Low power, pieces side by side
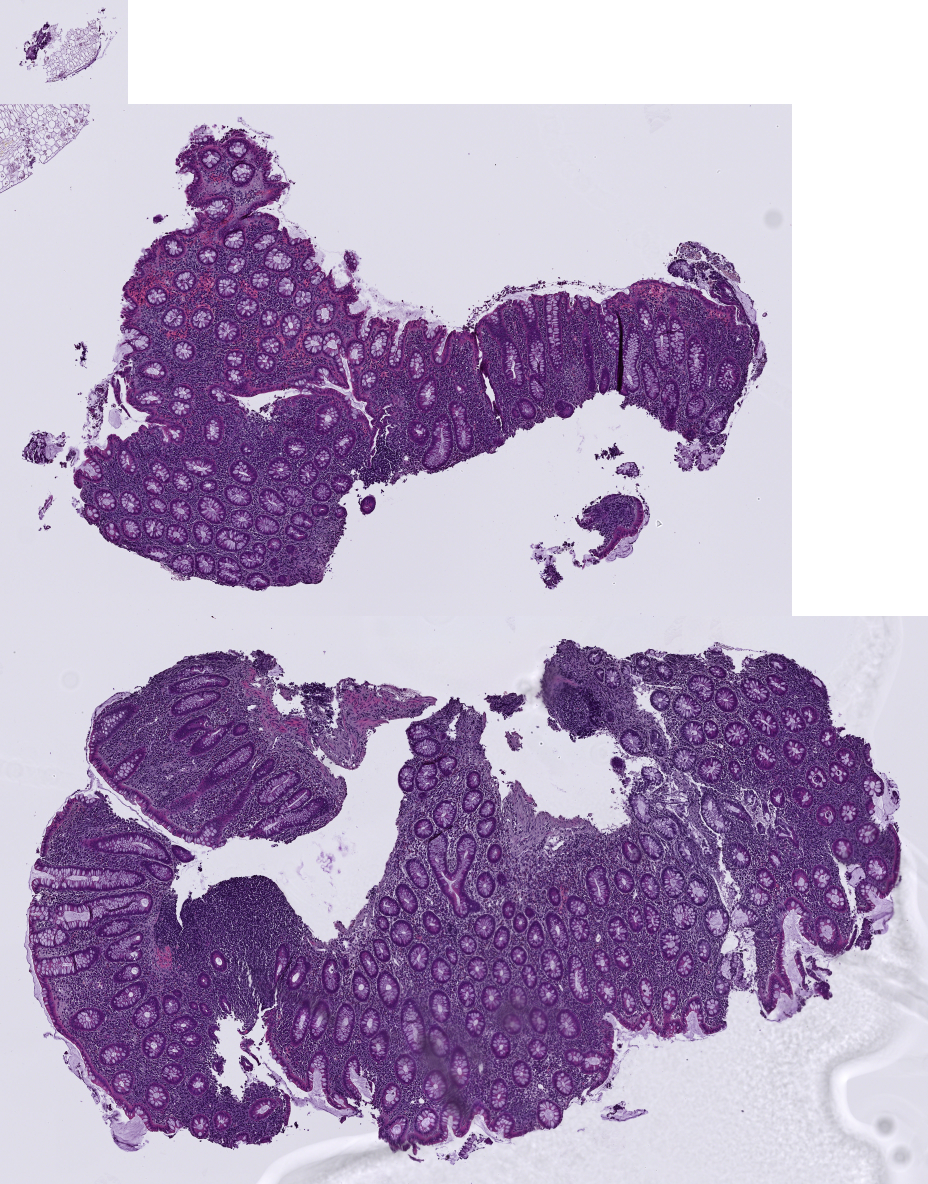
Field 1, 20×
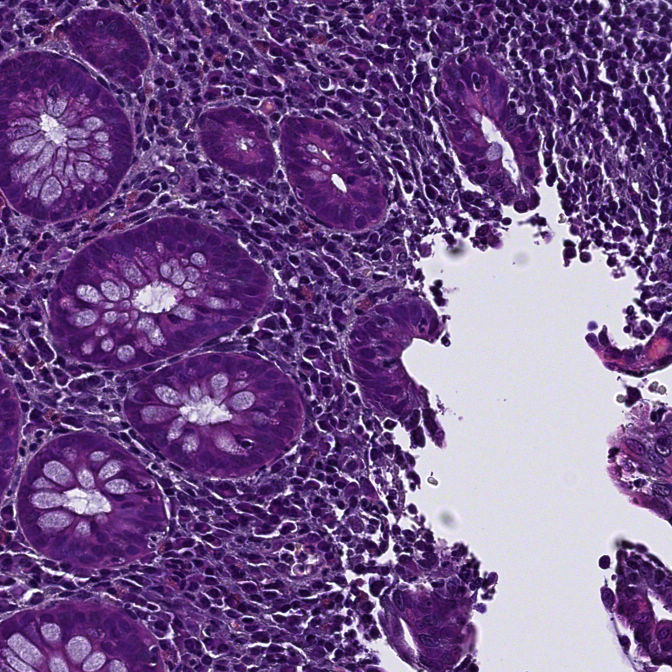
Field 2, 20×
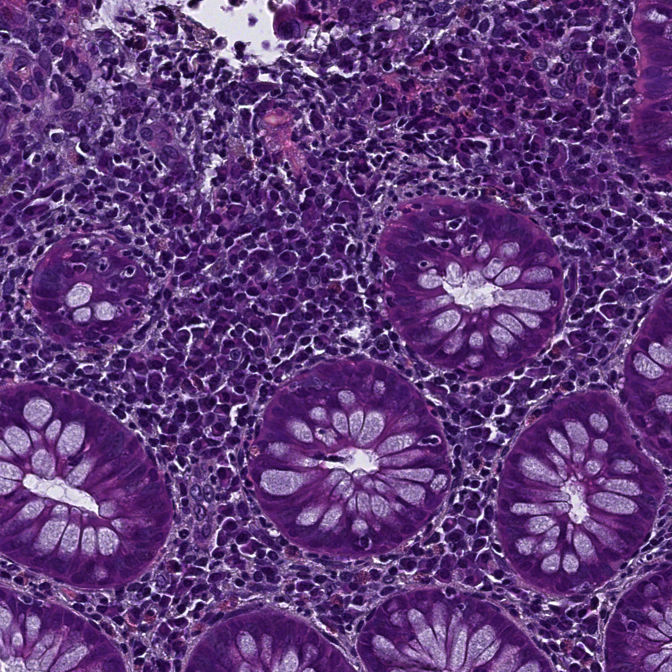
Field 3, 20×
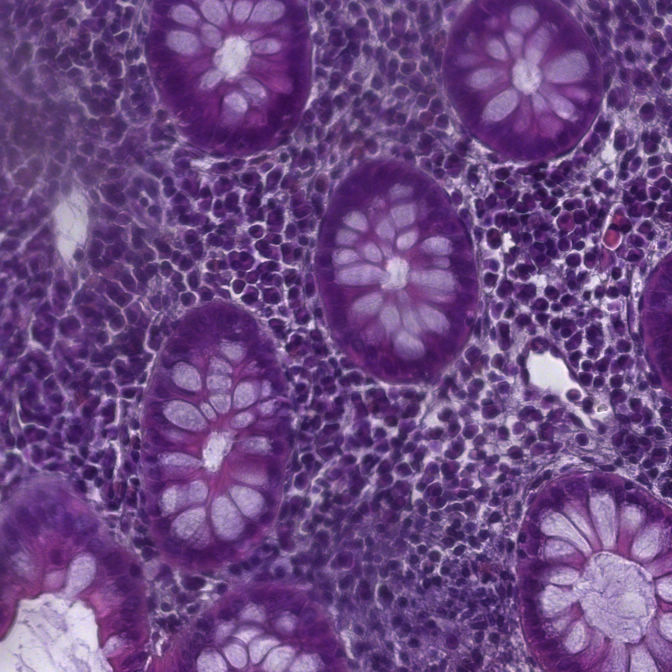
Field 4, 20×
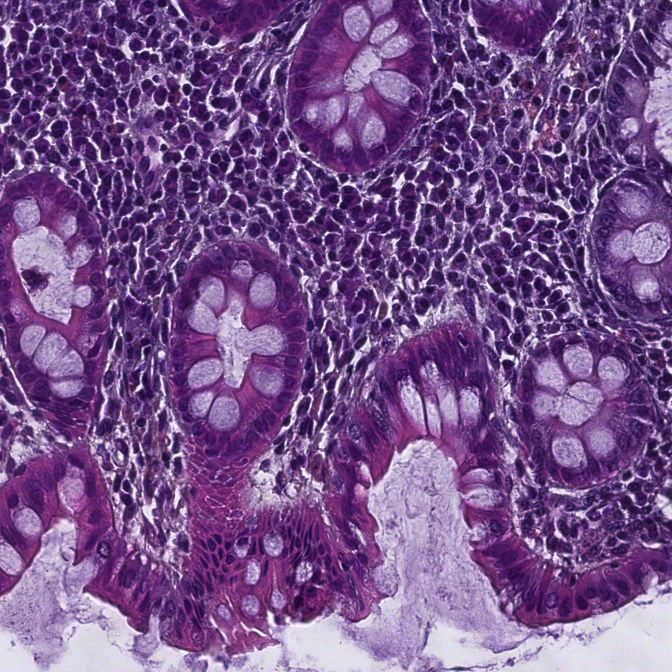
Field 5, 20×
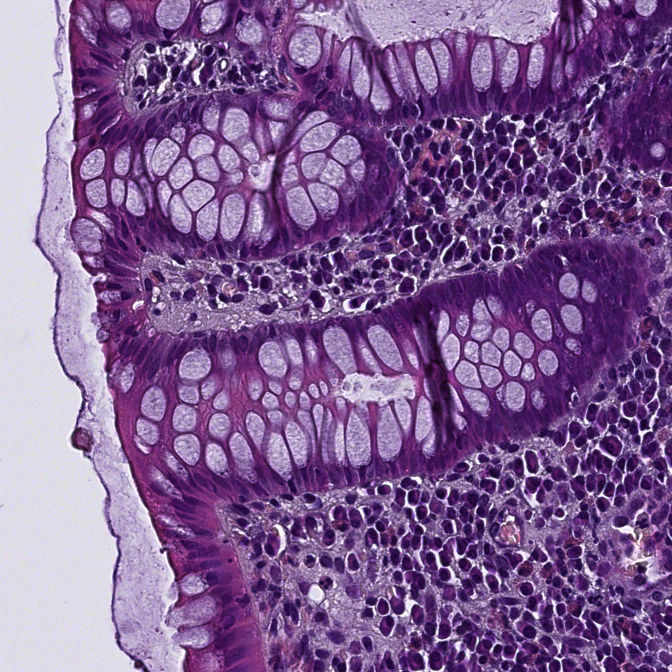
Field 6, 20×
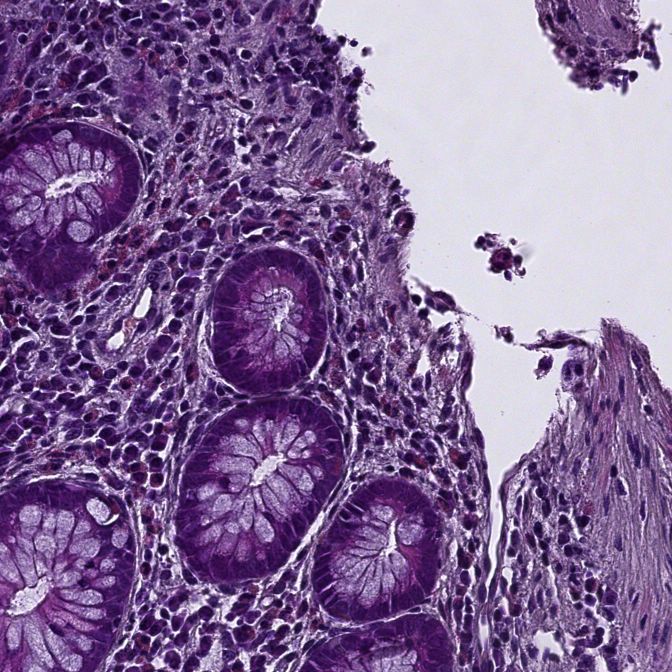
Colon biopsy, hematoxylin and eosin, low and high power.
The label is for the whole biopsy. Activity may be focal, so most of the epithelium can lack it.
Colonic mucosa with active inflammation (intraepithelial neutrophils), in inflammatory bowel disease.